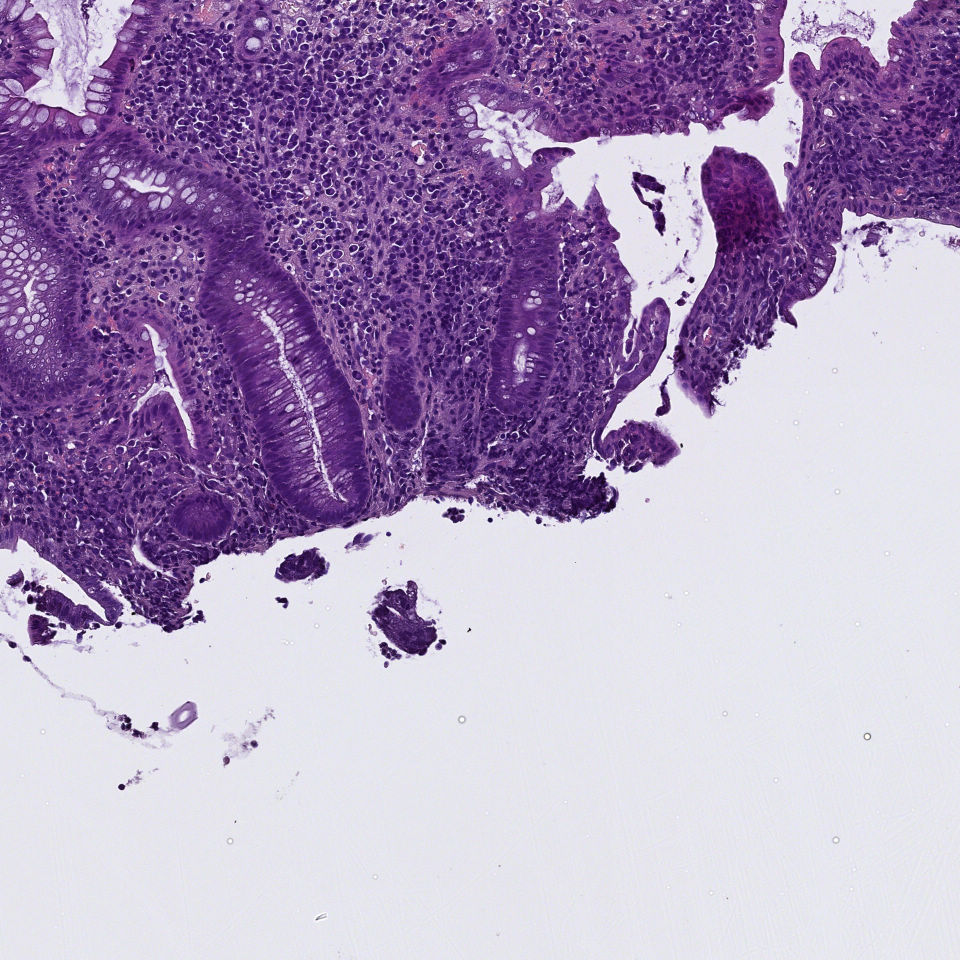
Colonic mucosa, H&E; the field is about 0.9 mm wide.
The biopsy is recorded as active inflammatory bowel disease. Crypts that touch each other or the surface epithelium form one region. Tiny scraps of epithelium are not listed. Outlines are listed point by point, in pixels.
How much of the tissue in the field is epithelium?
About 35%.
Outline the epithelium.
(0, 0) (0, 34) (14, 50) (0, 68) (1, 380) (43, 406) (80, 395) (95, 354) (80, 321) (82, 261) (34, 208) (48, 149) (82, 145) (74, 183) (117, 237) (171, 225) (204, 236) (198, 307) (234, 366) (274, 487) (308, 519) (330, 526) (355, 519) (371, 492) (362, 415) (311, 304) (264, 248) (261, 212) (221, 173) (162, 157) (117, 123) (130, 74) (171, 0) (131, 2) (79, 114) (28, 97) (57, 44) (47, 21) (28, 15) (30, 0)
(278, 0) (246, 0) (241, 9) (242, 21) (237, 37) (238, 47) (244, 56) (255, 57) (264, 49) (276, 21)
(471, 30) (436, 59) (418, 91) (444, 115) (456, 155) (475, 170) (480, 185) (510, 209) (511, 267) (498, 297) (488, 399) (503, 413) (527, 414) (540, 403) (555, 365) (560, 244) (572, 231) (595, 232) (620, 302) (630, 302) (634, 283) (615, 243) (619, 235) (597, 189) (582, 209) (567, 198) (554, 211) (543, 210) (543, 190) (553, 182) (553, 169) (570, 153) (568, 148) (538, 149) (525, 167) (513, 154) (494, 157) (484, 149) (492, 141) (479, 125) (473, 97) (498, 112) (520, 113) (527, 130) (557, 143) (576, 143) (594, 131) (586, 111) (558, 110) (507, 83) (480, 79) (493, 64) (496, 43) (487, 30)
(571, 1) (577, 10) (588, 17) (617, 22) (628, 17) (631, 13) (642, 7) (648, 0)
(959, 0) (918, 2) (910, 12) (892, 26) (891, 37) (888, 41) (888, 58) (884, 64) (881, 64) (867, 47) (850, 38) (839, 38) (830, 42) (821, 53) (817, 66) (807, 54) (799, 53) (790, 64) (789, 79) (796, 94) (803, 102) (803, 130) (797, 163) (794, 165) (788, 162) (783, 167) (787, 181) (785, 202) (782, 205) (769, 173) (764, 165) (754, 158) (732, 148) (716, 148) (704, 163) (701, 171) (701, 185) (705, 202) (715, 223) (717, 245) (713, 267) (681, 326) (679, 341) (672, 356) (672, 368) (677, 385) (692, 402) (702, 409) (706, 416) (712, 417) (720, 403) (707, 381) (691, 367) (690, 344) (697, 319) (716, 289) (730, 248) (730, 229) (725, 209) (716, 192) (715, 170) (723, 161) (728, 161) (753, 173) (759, 182) (769, 211) (768, 231) (775, 237) (786, 235) (791, 230) (797, 213) (799, 180) (807, 162) (810, 139) (816, 129) (814, 124) (816, 99) (821, 95) (823, 88) (837, 76) (855, 76) (868, 81) (883, 100) (888, 100) (904, 91) (911, 82) (916, 63) (916, 54) (911, 42) (911, 30) (935, 14) (959, 10)
(788, 0) (767, 0) (758, 16) (758, 66) (755, 75) (729, 102) (728, 112) (741, 120) (759, 119) (773, 104) (775, 91) (772, 84) (778, 81) (784, 70) (785, 43) (781, 22)
(959, 213) (945, 208) (879, 203) (863, 198) (853, 198) (841, 203) (830, 218) (828, 228) (819, 234) (802, 268) (802, 274) (787, 288) (781, 297) (779, 314) (787, 323) (795, 325) (796, 320) (791, 310) (794, 305) (815, 297) (827, 284) (837, 261) (835, 245) (840, 240) (842, 234) (843, 213) (845, 211) (853, 212) (859, 216) (869, 214) (888, 220) (926, 220) (959, 228)
(120, 309) (118, 329) (133, 346) (137, 373) (118, 420) (95, 426) (91, 439) (113, 449) (129, 437) (149, 436) (179, 461) (204, 466) (214, 457) (215, 440) (180, 331) (148, 306)
(396, 329) (386, 342) (389, 356) (384, 410) (389, 423) (403, 432) (415, 426) (423, 405) (418, 393) (419, 361) (412, 338) (404, 329)
(661, 297) (643, 309) (634, 349) (623, 366) (623, 373) (610, 395) (610, 402) (597, 423) (593, 438) (594, 449) (605, 460) (620, 458) (628, 463) (646, 455) (660, 466) (679, 454) (679, 448) (671, 438) (650, 425) (632, 420) (605, 436) (603, 434) (617, 406) (652, 374) (666, 348) (671, 311)
(195, 491) (181, 500) (171, 522) (183, 536) (207, 543) (222, 537) (230, 528) (234, 508) (215, 492)
(423, 445) (423, 461) (438, 472) (461, 477) (473, 471) (478, 464) (478, 460) (468, 455) (463, 446) (453, 438) (432, 438)
(0, 527) (0, 550) (14, 550) (18, 547) (19, 540) (24, 541) (44, 560) (76, 582) (104, 614) (101, 616) (89, 606) (75, 603) (54, 590) (47, 590) (38, 598) (37, 608) (40, 611) (55, 616) (77, 629) (108, 626) (117, 621) (123, 608) (119, 601) (95, 575) (79, 566) (44, 531) (20, 519)
(34, 615) (30, 619) (31, 639) (37, 645) (46, 645) (51, 642) (55, 636) (55, 632) (51, 629) (51, 624) (46, 618)
(328, 569) (324, 558) (313, 548) (298, 556) (295, 554) (288, 556) (276, 570) (276, 576) (285, 582) (300, 581) (307, 578) (317, 579) (325, 575)
(410, 580) (405, 589) (382, 590) (382, 601) (372, 613) (372, 618) (385, 637) (398, 648) (421, 656) (437, 639) (437, 632) (432, 622) (425, 621) (418, 614) (419, 589)